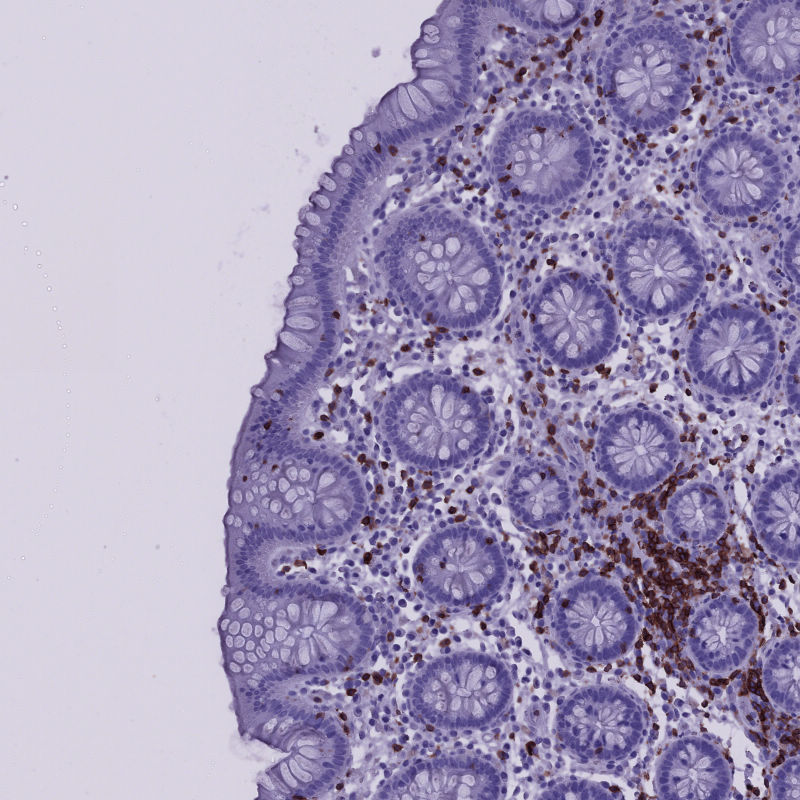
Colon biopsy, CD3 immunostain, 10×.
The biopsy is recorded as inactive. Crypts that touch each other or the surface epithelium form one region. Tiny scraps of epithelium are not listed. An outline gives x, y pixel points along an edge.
Epithelium:
589,0 443,0 410,47 412,78 385,93 349,132 298,214 282,325 265,357 264,376 250,391 222,518 226,574 216,628 241,734 282,754 258,780 254,799 323,799 352,759 348,738 334,718 287,690 301,680 350,672 372,647 364,604 330,586 280,579 271,567 280,548 346,537 366,507 354,465 302,432 339,345 341,263 366,232 400,161 472,105 478,59 497,26 558,32 580,18
521,111 497,129 489,150 490,172 501,192 513,201 551,207 589,181 591,142 567,116
672,23 651,21 630,28 606,58 606,98 617,118 634,131 656,131 673,123 693,82 694,48
754,0 735,21 729,38 738,70 762,85 798,76 799,0
393,216 374,244 388,288 428,325 467,329 486,321 501,301 502,276 477,226 448,208 419,206
641,222 618,247 614,260 617,286 626,303 647,314 664,317 678,313 702,288 702,255 693,239 670,222
732,130 705,149 697,165 697,185 712,210 728,218 745,218 773,204 786,176 772,145 759,136
799,226 789,236 783,252 784,265 798,285 799,285
389,392 380,416 381,431 400,460 428,470 452,468 484,446 491,421 478,392 453,377 418,373
570,270 549,277 532,299 530,325 534,339 554,362 582,369 609,355 618,320 602,289
725,302 707,312 692,330 687,364 706,389 739,397 766,382 777,358 777,340 760,313
799,345 788,363 784,382 787,400 799,415
539,461 520,468 511,476 505,499 517,519 533,528 546,528 565,518 571,507 568,483 558,470
633,408 614,414 599,436 601,469 614,485 642,491 673,469 680,445 675,429 661,416
696,482 682,488 670,499 665,517 672,533 683,542 706,544 719,538 727,523 728,511 714,487
790,467 766,483 752,511 767,549 782,559 799,561 799,468
461,524 431,535 421,545 413,573 424,593 438,603 473,606 500,589 506,563 493,537
579,581 566,590 558,604 556,636 581,660 600,663 616,659 629,649 637,631 632,608 613,583 600,578
731,596 716,598 702,608 688,630 688,644 701,665 717,673 743,663 758,633 758,621 753,612
781,642 768,658 763,683 774,702 799,712 799,638
502,780 494,766 477,757 441,756 402,770 373,799 498,799
501,662 472,650 435,659 413,678 413,711 444,729 478,729 490,724 507,708 513,694 513,680
612,685 602,683 577,690 556,714 555,737 580,758 619,759 640,741 641,712 630,695
659,760 655,785 660,799 726,799 731,788 730,769 719,749 695,737 679,740
799,758 788,761 777,771 772,786 774,799 799,799
615,799 595,782 585,779 561,783 538,799
Epithelium makes up about 45% of the tissue, in 26 regions, 10 cut by the border.